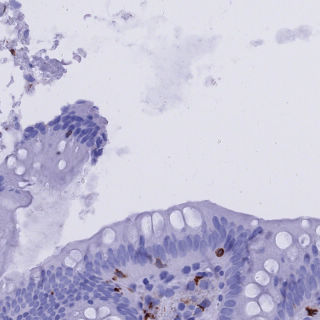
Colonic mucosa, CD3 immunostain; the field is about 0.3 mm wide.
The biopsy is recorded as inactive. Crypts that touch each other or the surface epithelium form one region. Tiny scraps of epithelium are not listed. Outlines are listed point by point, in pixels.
Epithelium makes up about 65% of the tissue, in 1 region, 1 cut by the border.
Epithelium:
0,164 0,319 143,319 119,282 187,261 225,268 215,319 295,319 319,302 319,217 264,218 208,199 134,213 17,270 19,213 39,189 68,188 105,154 108,125 88,100 28,126